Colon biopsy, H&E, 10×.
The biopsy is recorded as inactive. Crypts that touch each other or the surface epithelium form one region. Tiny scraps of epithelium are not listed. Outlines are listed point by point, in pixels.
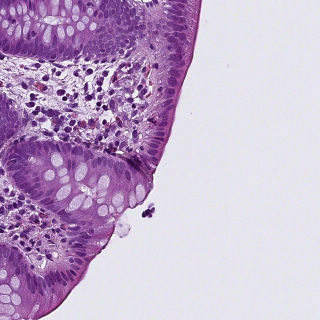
Epithelium makes up about 60% of the tissue, in 2 regions, 2 cut by the border.
Epithelium:
(0, 92) (0, 148) (17, 135) (23, 126) (22, 117) (14, 103)
(203, 0) (163, 0) (154, 12) (127, 0) (0, 0) (5, 53) (51, 62) (101, 60) (139, 43) (157, 61) (146, 129) (134, 152) (111, 158) (37, 139) (7, 151) (3, 163) (13, 185) (51, 212) (68, 237) (58, 259) (43, 268) (0, 243) (0, 319) (40, 319) (57, 309) (125, 212) (147, 199) (195, 52)